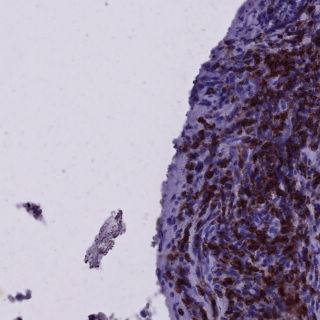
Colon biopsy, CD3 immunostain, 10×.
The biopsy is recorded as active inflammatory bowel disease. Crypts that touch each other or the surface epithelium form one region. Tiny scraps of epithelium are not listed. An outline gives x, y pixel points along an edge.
There is no epithelium in this field.